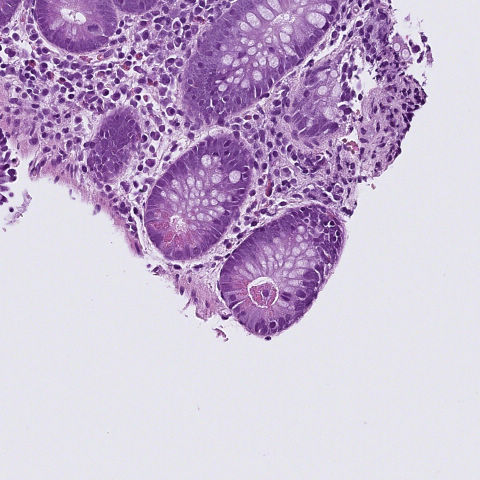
Colon biopsy, H&E, 10×.
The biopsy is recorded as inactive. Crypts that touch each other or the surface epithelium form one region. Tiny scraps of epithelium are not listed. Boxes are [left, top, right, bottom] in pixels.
Epithelium:
[33, 0, 159, 55]
[80, 108, 141, 187]
[181, 0, 342, 126]
[290, 60, 353, 142]
[0, 128, 18, 205]
[144, 134, 253, 263]
[218, 205, 344, 338]
Epithelium makes up about 45% of the tissue, in 7 regions, 3 cut by the border.